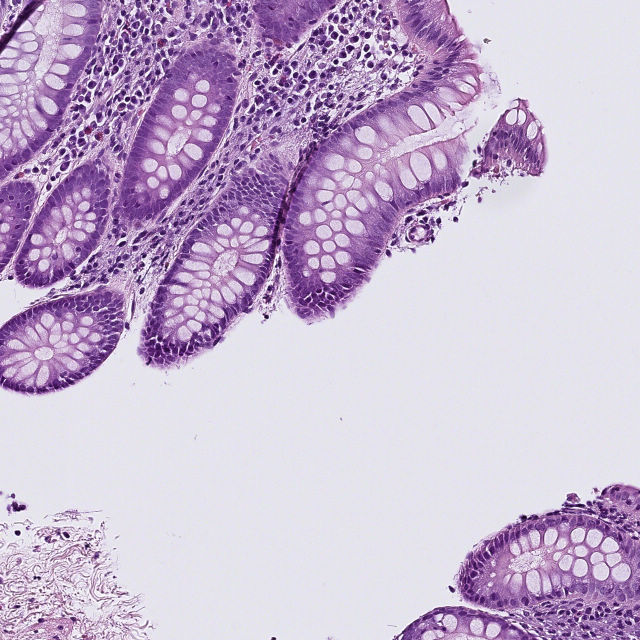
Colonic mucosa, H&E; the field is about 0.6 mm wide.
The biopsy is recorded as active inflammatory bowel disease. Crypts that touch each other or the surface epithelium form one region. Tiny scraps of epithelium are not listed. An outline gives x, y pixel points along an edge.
Epithelium makes up about 55% of the tissue, in 10 regions, 8 cut by the border.
Epithelium:
105,0 59,0 55,54 39,78 46,38 36,26 51,0 0,0 0,180 31,161 62,124 98,40
220,37 193,46 176,61 140,125 119,192 118,209 131,225 170,207 205,169 225,135 241,76 233,48
447,0 396,0 406,35 430,56 415,82 313,144 291,184 291,166 278,152 231,178 157,289 140,339 148,364 164,369 210,349 249,310 280,245 295,313 334,317 370,280 403,215 460,186 470,152 460,137 419,150 430,168 426,178 409,153 376,159 421,131 412,109 438,109 443,90 464,106 481,90 475,54
256,23 263,37 287,45 297,42 343,0 256,0
525,106 510,109 500,117 479,150 482,165 507,162 528,173 542,172 543,128
94,161 75,169 51,193 20,250 37,190 28,181 14,181 0,188 0,274 17,253 15,274 19,282 32,289 47,288 70,276 99,245 108,222 111,189
123,293 99,288 13,317 0,330 0,385 41,396 74,386 94,372 128,327
614,486 610,490 609,497 621,506 639,515 639,489 631,485 623,484
401,638 539,639 501,617 461,606 440,607 414,621
639,542 585,515 549,516 486,540 461,567 457,586 466,600 493,610 565,598 636,602